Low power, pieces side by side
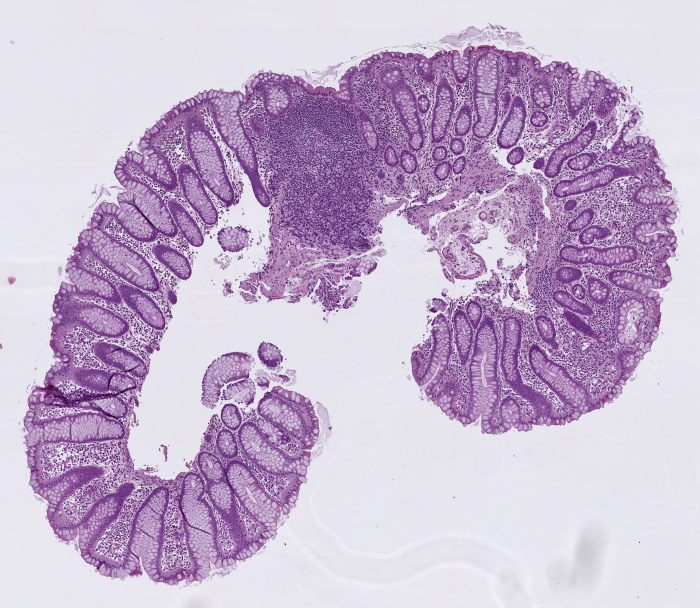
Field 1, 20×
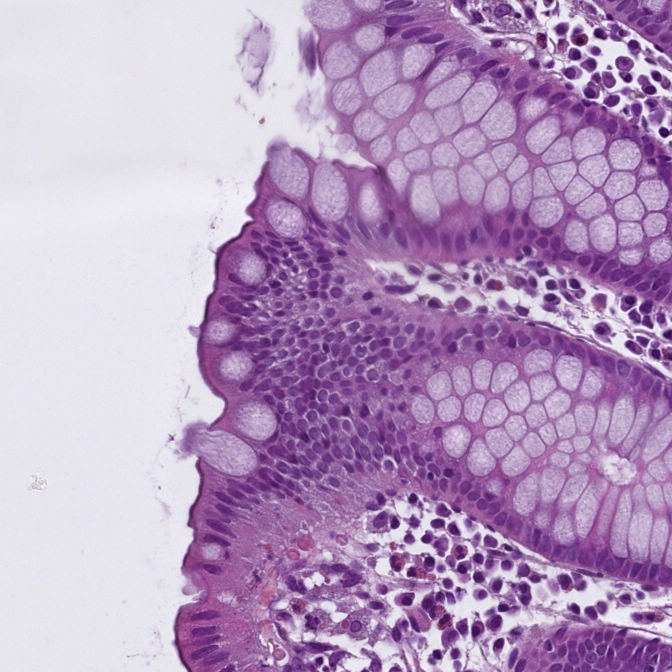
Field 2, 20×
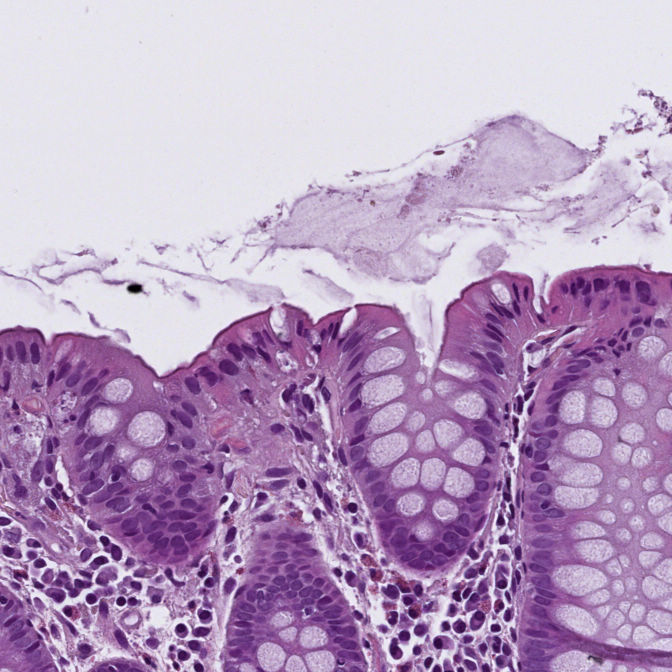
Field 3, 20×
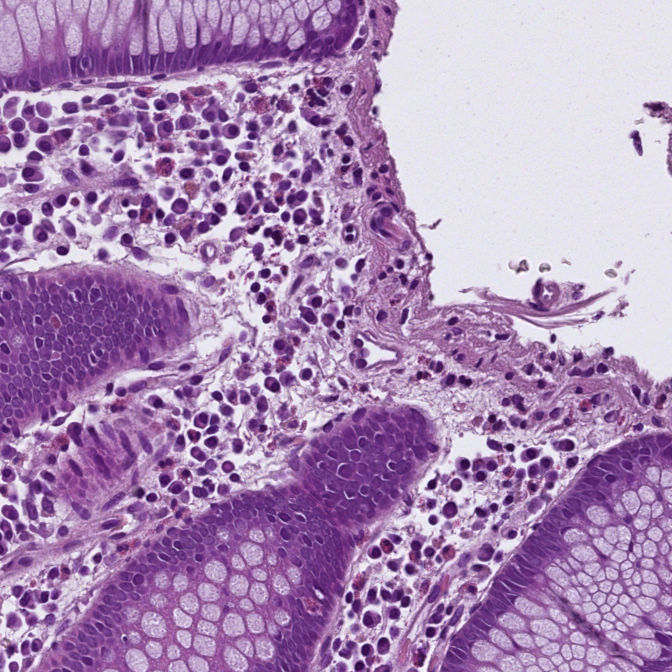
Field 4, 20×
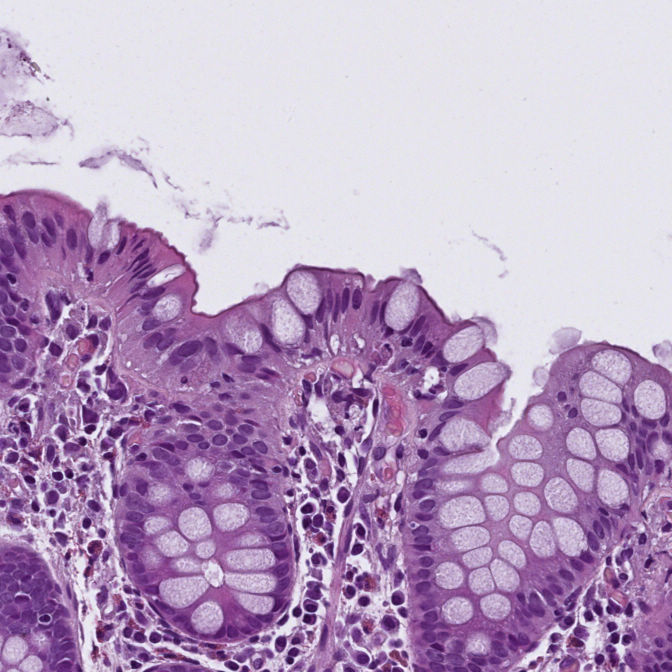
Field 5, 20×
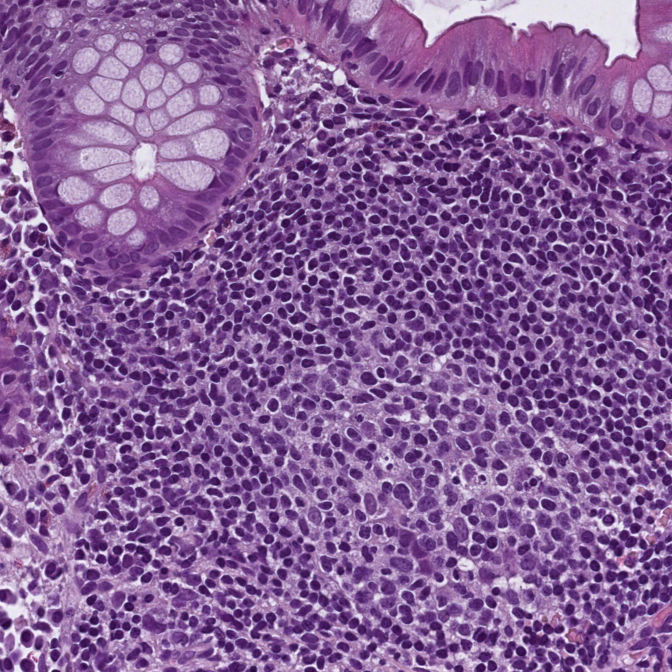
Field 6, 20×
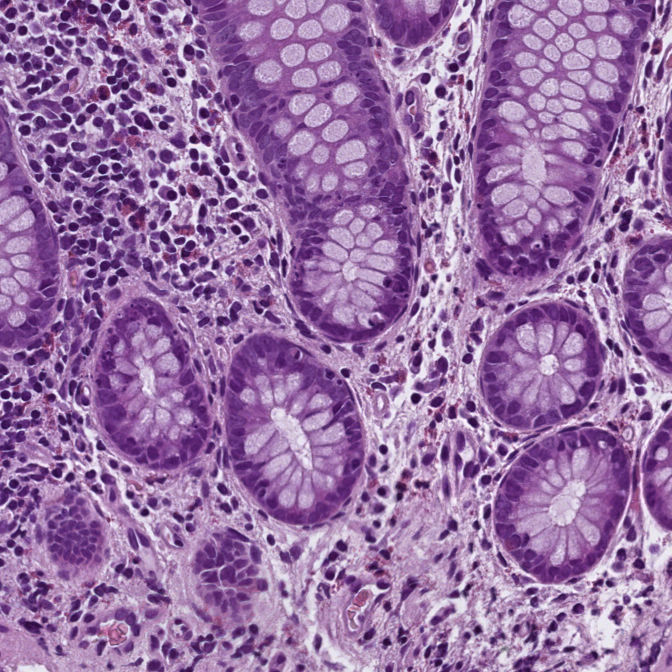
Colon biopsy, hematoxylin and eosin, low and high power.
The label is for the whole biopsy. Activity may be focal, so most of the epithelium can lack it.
Colonic mucosa without active inflammation.